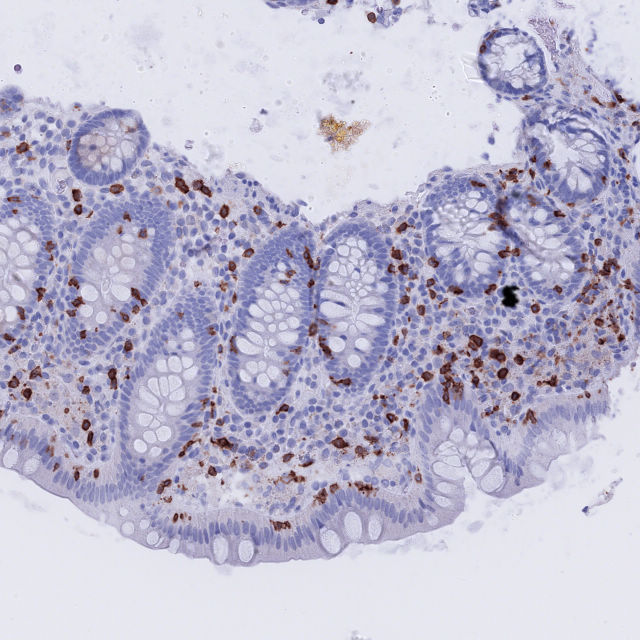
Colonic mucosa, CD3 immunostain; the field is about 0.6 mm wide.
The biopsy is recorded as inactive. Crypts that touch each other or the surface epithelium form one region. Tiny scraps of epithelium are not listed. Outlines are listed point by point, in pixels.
Epithelium makes up about 50% of the tissue, in 10 regions, 4 cut by the border.
Epithelium:
(134, 110) (102, 111) (78, 129) (70, 148) (70, 166) (79, 180) (89, 186) (105, 186) (136, 169) (147, 151) (150, 132)
(467, 2) (467, 8) (470, 14) (477, 18) (487, 16) (502, 6) (501, 0) (469, 0)
(489, 33) (479, 47) (477, 67) (490, 88) (519, 97) (538, 92) (548, 84) (545, 55) (533, 37) (517, 27) (502, 27)
(542, 104) (523, 125) (536, 171) (560, 201) (593, 201) (607, 186) (612, 169) (611, 147) (597, 130) (563, 105)
(33, 185) (0, 203) (0, 356) (26, 330) (55, 261) (56, 212)
(161, 192) (109, 200) (88, 223) (69, 265) (63, 344) (72, 359) (106, 350) (162, 288) (176, 235)
(376, 226) (360, 220) (335, 229) (316, 278) (310, 231) (292, 228) (257, 248) (241, 275) (228, 344) (228, 380) (240, 411) (260, 415) (288, 396) (311, 340) (346, 399) (368, 385) (397, 312) (396, 273)
(424, 200) (419, 222) (430, 264) (453, 294) (478, 299) (489, 293) (511, 255) (525, 281) (550, 302) (565, 301) (579, 288) (588, 263) (585, 244) (540, 196) (500, 194) (475, 175) (457, 175)
(0, 390) (1, 468) (147, 549) (232, 568) (333, 559) (349, 547) (451, 525) (467, 507) (459, 470) (485, 495) (510, 499) (544, 483) (560, 456) (603, 440) (598, 422) (613, 413) (606, 388) (546, 398) (527, 410) (512, 444) (504, 447) (461, 379) (433, 381) (417, 403) (421, 479) (415, 491) (397, 495) (335, 484) (300, 515) (275, 520) (241, 505) (189, 515) (166, 498) (170, 473) (198, 442) (217, 388) (219, 313) (203, 281) (180, 293) (126, 373) (117, 402) (117, 451) (104, 469) (74, 463) (45, 427) (14, 415)
(639, 257) (631, 265) (631, 273) (628, 279) (628, 290) (630, 293) (632, 310) (631, 323) (633, 328) (632, 340) (634, 344) (639, 347)